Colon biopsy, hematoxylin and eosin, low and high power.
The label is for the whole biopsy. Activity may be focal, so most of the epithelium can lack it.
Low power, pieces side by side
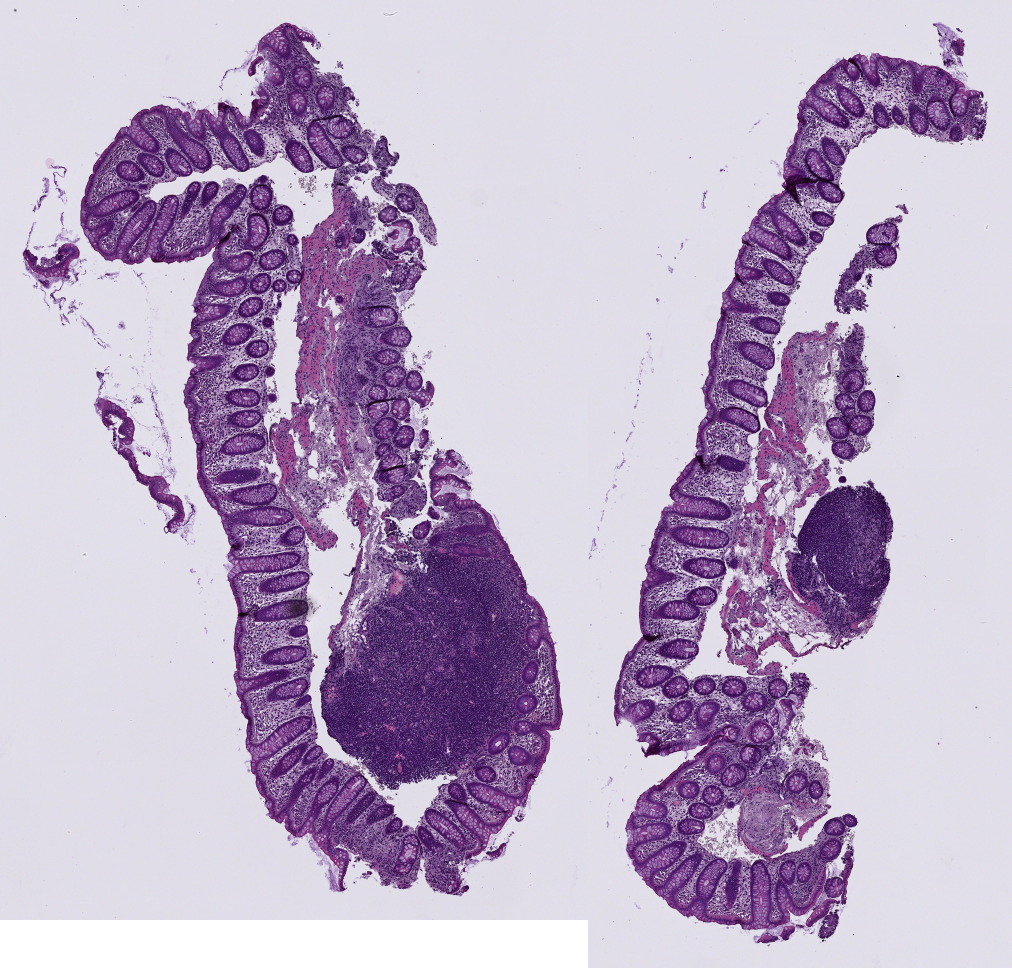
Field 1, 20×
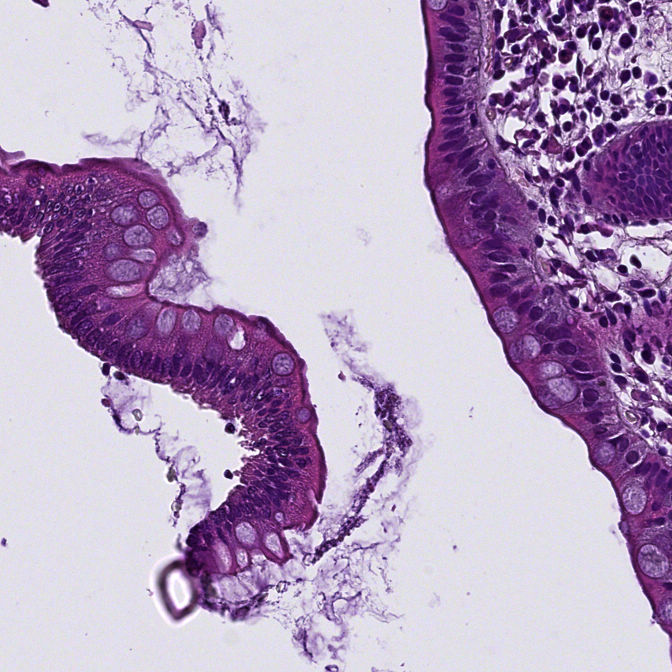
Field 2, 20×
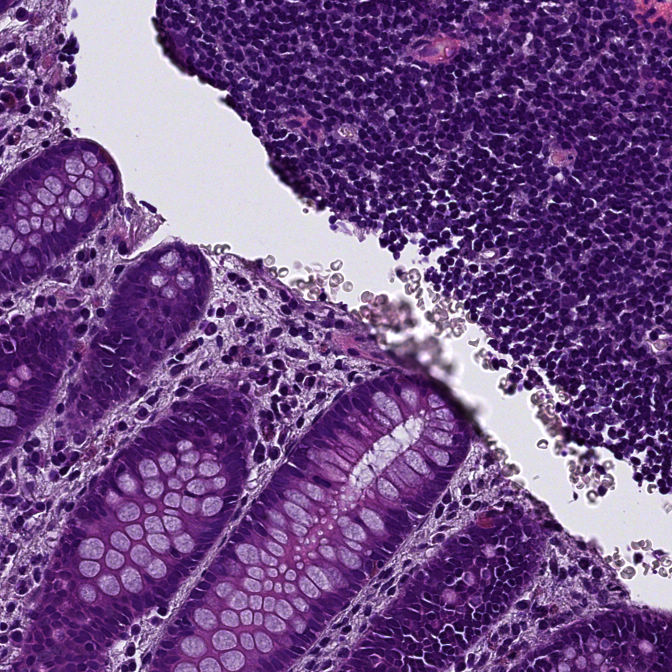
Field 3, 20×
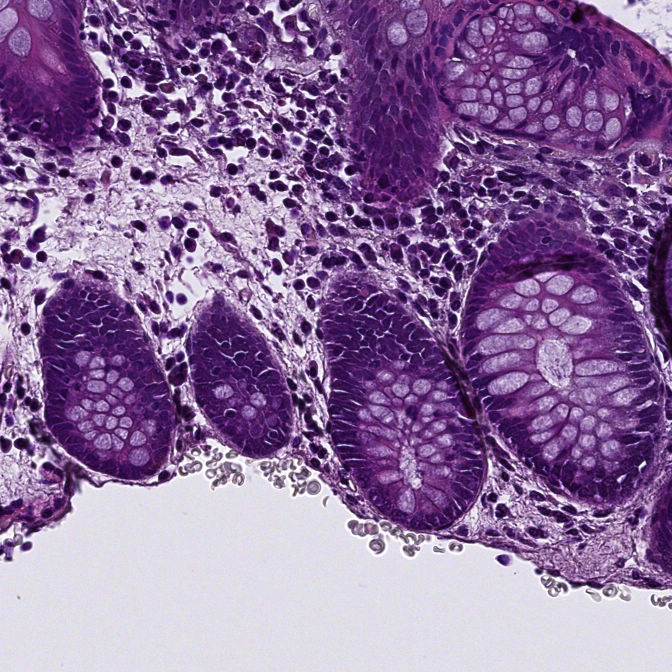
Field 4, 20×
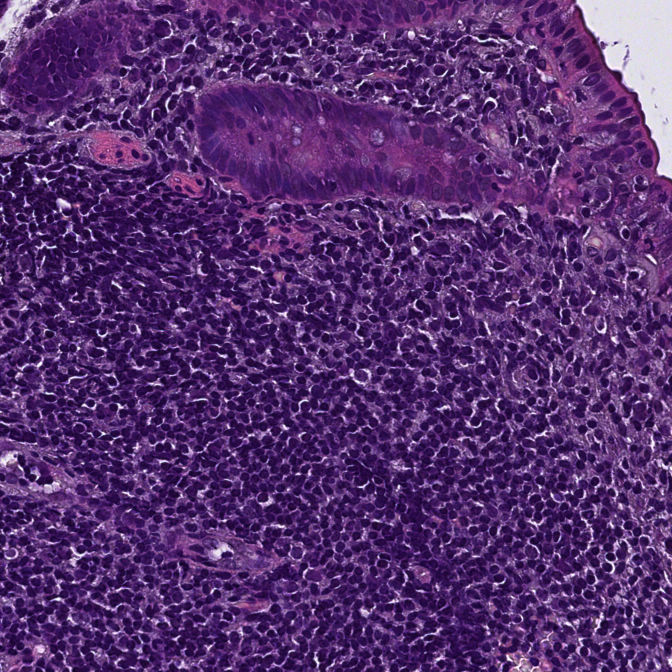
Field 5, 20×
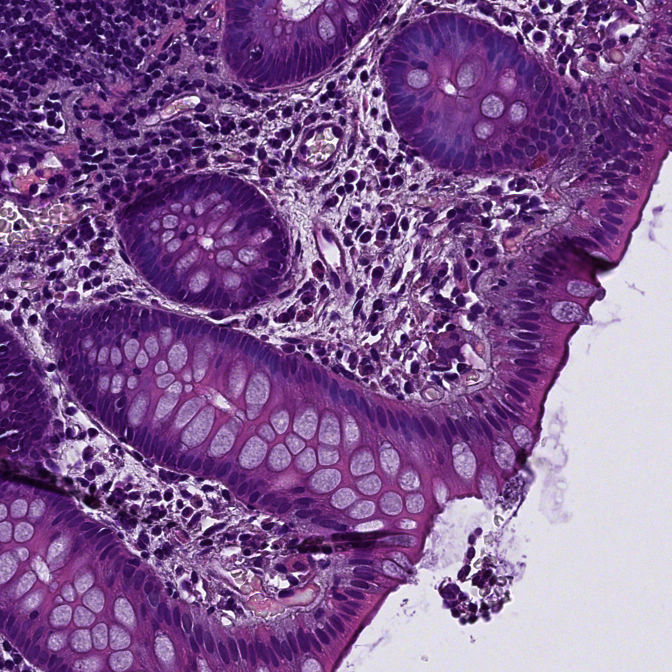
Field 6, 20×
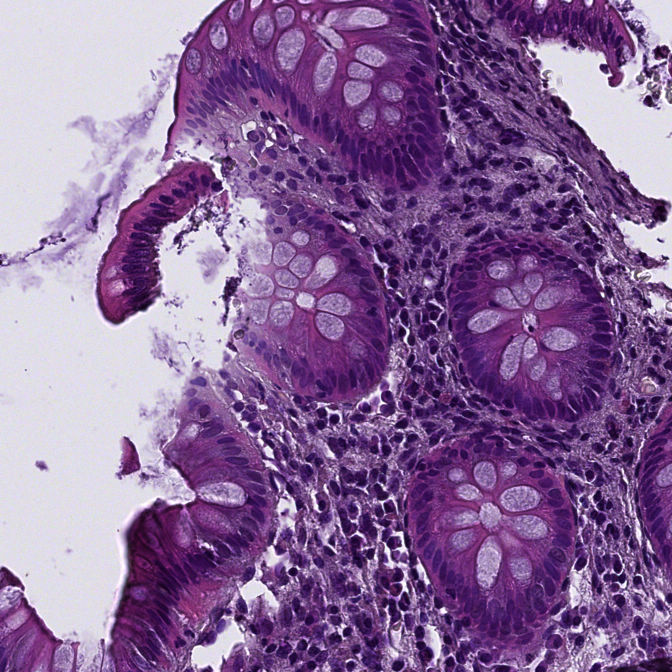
Colonic mucosa without active inflammation.